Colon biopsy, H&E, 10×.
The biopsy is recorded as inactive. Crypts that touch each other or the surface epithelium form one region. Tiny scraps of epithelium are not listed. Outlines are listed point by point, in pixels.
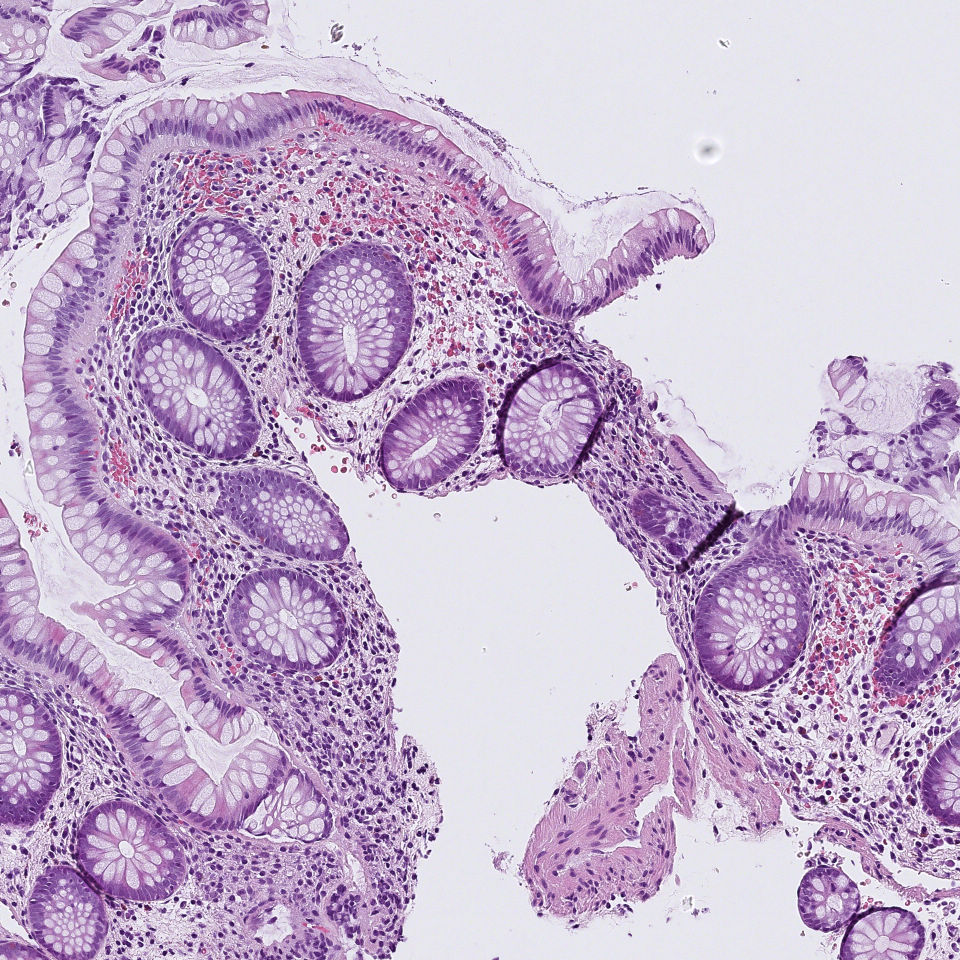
Epithelium:
(0, 0) (0, 40) (9, 47) (7, 53) (0, 52) (0, 256) (35, 239) (42, 229) (70, 222) (72, 212) (87, 201) (90, 171) (121, 182) (92, 186) (88, 227) (51, 266) (27, 307) (22, 381) (36, 479) (41, 491) (53, 494) (62, 509) (74, 549) (104, 581) (126, 588) (91, 609) (102, 632) (167, 669) (182, 682) (185, 706) (197, 706) (193, 716) (201, 729) (217, 742) (234, 744) (251, 732) (255, 718) (209, 680) (204, 662) (169, 629) (191, 591) (186, 556) (166, 533) (130, 513) (102, 486) (99, 424) (69, 361) (121, 242) (138, 174) (155, 143) (169, 138) (237, 154) (291, 131) (323, 128) (415, 163) (483, 218) (528, 303) (561, 321) (605, 307) (653, 275) (656, 265) (675, 256) (696, 257) (710, 241) (691, 213) (663, 209) (651, 215) (651, 224) (640, 221) (608, 257) (574, 282) (556, 260) (550, 236) (537, 224) (538, 215) (504, 187) (492, 190) (487, 177) (477, 175) (473, 158) (439, 129) (339, 94) (297, 89) (249, 92) (228, 101) (199, 99) (191, 110) (185, 99) (160, 100) (103, 140) (106, 109) (92, 104) (72, 78) (30, 75) (46, 58) (52, 25) (37, 9) (49, 1); excluding (83, 137) (84, 142) (81, 149) (71, 158) (70, 167) (77, 169) (78, 172) (65, 181) (60, 189) (60, 195) (55, 201) (46, 203) (42, 208) (38, 208) (37, 204) (44, 194) (45, 184) (38, 176) (36, 170) (54, 164) (66, 157) (71, 143) (75, 139)
(145, 0) (104, 0) (99, 6) (90, 6) (74, 14) (66, 22) (62, 34) (67, 40) (85, 44) (90, 50) (88, 58) (93, 59) (116, 44) (107, 33) (121, 29) (115, 17) (125, 15) (127, 7) (135, 7)
(268, 1) (208, 0) (211, 3) (209, 6) (178, 14) (168, 29) (162, 24) (147, 25) (138, 40) (128, 48) (130, 52) (136, 54) (133, 58) (113, 52) (103, 57) (95, 66) (86, 63) (84, 67) (88, 72) (113, 82) (126, 81) (131, 74) (135, 74) (149, 83) (154, 83) (157, 78) (164, 77) (160, 60) (164, 59) (165, 55) (160, 48) (164, 45) (168, 34) (186, 41) (190, 38) (190, 27) (203, 23) (206, 37) (218, 33) (226, 35) (233, 33) (236, 41) (241, 44) (260, 35) (256, 27) (264, 26) (270, 12)
(201, 219) (171, 255) (170, 286) (193, 326) (238, 342) (257, 330) (269, 310) (274, 286) (268, 258) (244, 225) (223, 217)
(375, 242) (331, 251) (298, 288) (297, 345) (305, 371) (322, 395) (344, 404) (380, 388) (403, 359) (412, 333) (415, 295) (404, 263); excluding (346, 325) (352, 326) (356, 332) (355, 334) (357, 341) (357, 355) (353, 363) (350, 363) (348, 361) (345, 349) (343, 330)
(144, 335) (136, 346) (133, 381) (160, 425) (213, 460) (228, 461) (248, 452) (257, 442) (260, 423) (234, 365) (183, 330) (159, 328)
(478, 380) (462, 375) (436, 382) (389, 422) (377, 463) (390, 485) (402, 491) (423, 491) (445, 481) (471, 458) (485, 428) (485, 396)
(572, 363) (544, 360) (506, 392) (495, 445) (502, 461) (523, 479) (547, 480) (572, 471) (588, 458) (604, 420) (600, 395) (591, 377)
(953, 381) (935, 377) (921, 416) (899, 432) (880, 433) (876, 446) (843, 454) (834, 441) (872, 432) (843, 412) (816, 422) (809, 433) (817, 457) (838, 456) (852, 472) (821, 472) (815, 496) (811, 474) (804, 474) (786, 503) (750, 518) (747, 552) (704, 589) (693, 641) (716, 683) (738, 693) (757, 691) (801, 654) (813, 610) (812, 574) (796, 541) (804, 528) (893, 539) (935, 561) (936, 572) (912, 590) (882, 630) (873, 664) (882, 693) (897, 699) (913, 692) (959, 645) (959, 550) (938, 532) (938, 522) (916, 524) (915, 502) (930, 498) (941, 506) (944, 494) (951, 500) (959, 494) (959, 452) (949, 453) (959, 433); excluding (861, 477) (866, 472) (873, 472) (875, 479) (888, 484) (900, 486) (904, 490) (902, 492) (890, 490) (886, 493) (877, 491) (869, 495) (867, 493) (867, 488)
(856, 356) (849, 355) (842, 359) (835, 358) (826, 368) (831, 383) (841, 396) (843, 396) (858, 379) (866, 380) (869, 376) (864, 363)
(0, 498) (2, 649) (25, 666) (61, 680) (104, 717) (134, 773) (199, 828) (261, 838) (279, 832) (291, 844) (327, 839) (334, 826) (330, 803) (317, 780) (294, 767) (283, 750) (263, 743) (250, 747) (221, 786) (190, 757) (178, 738) (168, 705) (140, 689) (133, 698) (120, 700) (124, 684) (106, 662) (88, 670) (85, 657) (94, 645) (88, 644) (75, 656) (80, 638) (67, 644) (70, 631) (49, 617) (38, 629) (20, 630) (25, 616) (16, 608) (39, 585) (19, 529)
(219, 485) (217, 508) (268, 549) (315, 563) (344, 555) (350, 538) (341, 518) (295, 476) (254, 467) (229, 475)
(633, 499) (631, 511) (636, 523) (675, 557) (698, 555) (714, 543) (715, 537) (702, 523) (657, 492) (647, 490)
(672, 434) (668, 438) (669, 453) (686, 482) (696, 493) (710, 501) (730, 505) (735, 499) (727, 491) (727, 484) (722, 482) (678, 435)
(239, 583) (228, 620) (247, 653) (293, 673) (312, 673) (336, 660) (347, 638) (346, 617) (319, 582) (291, 569) (264, 568)
(1, 688) (0, 822) (26, 828) (40, 819) (59, 788) (63, 741) (50, 713) (33, 695) (15, 687)
(959, 729) (929, 760) (921, 785) (921, 798) (927, 810) (953, 827) (959, 827)
(175, 836) (136, 804) (111, 800) (99, 805) (77, 834) (80, 868) (48, 868) (30, 894) (28, 919) (42, 949) (7, 942) (0, 945) (0, 959) (50, 959) (47, 952) (57, 959) (93, 959) (110, 925) (101, 893) (152, 903) (170, 897) (181, 885) (186, 857)
(805, 875) (799, 914) (815, 931) (844, 931) (840, 959) (919, 959) (925, 928) (914, 913) (882, 905) (863, 910) (855, 883) (840, 869) (821, 866)
Epithelium makes up about 45% of the tissue, in 19 regions, 9 cut by the border.